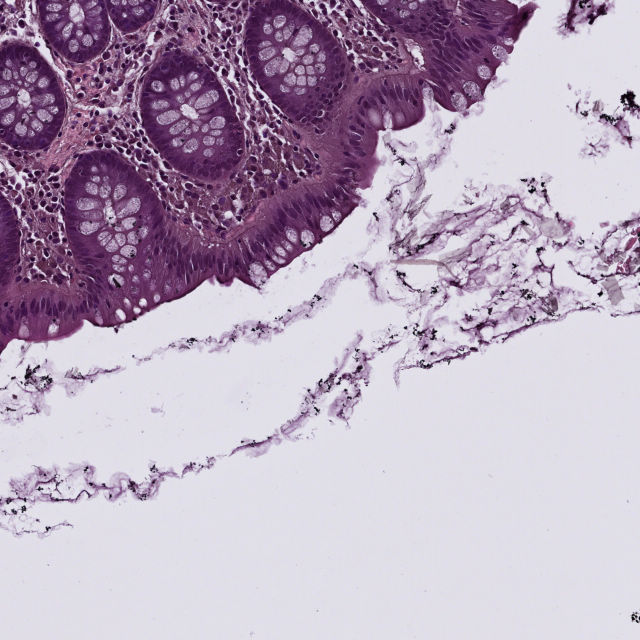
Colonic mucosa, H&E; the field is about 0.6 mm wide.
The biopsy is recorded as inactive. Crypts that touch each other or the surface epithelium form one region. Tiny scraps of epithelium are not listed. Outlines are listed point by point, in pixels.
Epithelium makes up about 45% of the tissue, in 4 regions, 3 cut by the border.
Epithelium:
(9, 41) (0, 49) (0, 139) (17, 149) (39, 151) (57, 137) (68, 104) (46, 59) (22, 41)
(528, 11) (511, 0) (359, 0) (422, 57) (401, 72) (361, 79) (327, 27) (289, 0) (260, 2) (245, 27) (251, 72) (321, 155) (322, 177) (277, 196) (229, 239) (210, 243) (176, 224) (123, 157) (84, 154) (65, 184) (64, 220) (75, 262) (66, 288) (13, 284) (21, 226) (0, 189) (0, 358) (15, 340) (52, 342) (86, 323) (135, 322) (205, 282) (255, 286) (333, 234) (359, 205) (377, 169) (382, 132) (421, 122) (429, 102) (456, 112) (484, 97) (513, 53)
(38, 24) (59, 54) (80, 64) (107, 46) (113, 23) (136, 31) (154, 18) (161, 0) (37, 0)
(169, 51) (143, 80) (143, 127) (163, 157) (183, 174) (210, 183) (225, 181) (238, 170) (245, 154) (243, 124) (221, 83) (205, 65) (181, 49)